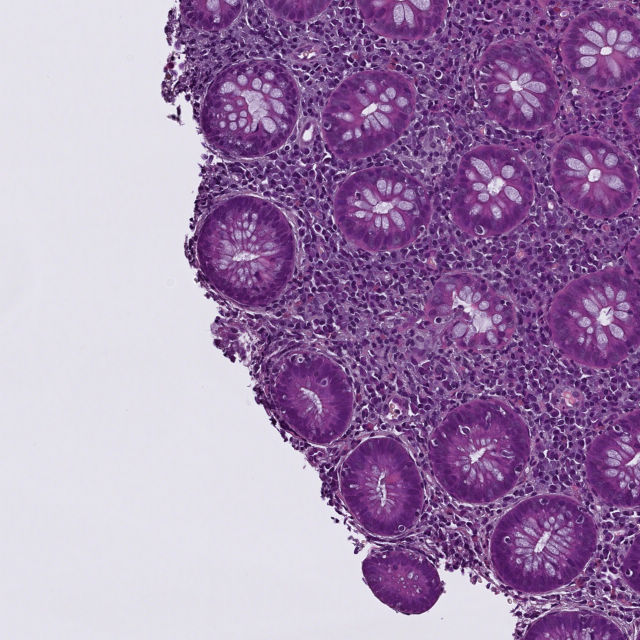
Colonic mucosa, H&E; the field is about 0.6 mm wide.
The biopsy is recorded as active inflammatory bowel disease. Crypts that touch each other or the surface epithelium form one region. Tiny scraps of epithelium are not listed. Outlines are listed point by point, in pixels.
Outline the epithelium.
(180, 10) (193, 27) (216, 32) (234, 21) (244, 0) (180, 0)
(277, 62) (251, 60) (217, 75) (200, 116) (200, 127) (213, 147) (252, 158) (285, 143) (299, 116) (301, 96) (292, 75)
(264, 1) (275, 14) (294, 22) (300, 22) (311, 19) (321, 13) (331, 0)
(407, 80) (389, 71) (364, 71) (339, 87) (323, 113) (325, 138) (336, 154) (361, 157) (404, 132) (416, 106)
(357, 0) (363, 16) (377, 31) (407, 40) (428, 36) (440, 26) (448, 0)
(493, 46) (482, 57) (478, 74) (479, 94) (490, 116) (522, 130) (548, 123) (560, 99) (548, 62) (528, 42)
(596, 9) (572, 24) (562, 49) (571, 73) (590, 88) (612, 90) (639, 77) (639, 23) (615, 9)
(639, 85) (631, 93) (626, 102) (625, 107) (626, 117) (638, 134) (639, 134)
(233, 197) (203, 222) (197, 235) (198, 259) (217, 289) (245, 307) (258, 308) (275, 300) (286, 286) (297, 245) (290, 224) (276, 207) (257, 197)
(348, 179) (337, 193) (333, 212) (339, 227) (360, 246) (382, 251) (407, 245) (429, 221) (432, 202) (427, 189) (410, 174) (373, 168)
(503, 147) (479, 147) (468, 153) (456, 174) (452, 216) (462, 229) (476, 235) (497, 235) (514, 227) (534, 198) (529, 170)
(566, 140) (554, 156) (556, 185) (566, 201) (574, 208) (602, 219) (629, 208) (637, 184) (627, 156) (603, 140) (591, 137)
(303, 354) (287, 363) (278, 378) (275, 398) (301, 435) (315, 443) (328, 443) (344, 432) (351, 419) (351, 384) (329, 359)
(439, 281) (428, 295) (427, 315) (447, 341) (469, 351) (494, 350) (505, 344) (515, 328) (516, 315) (495, 287) (467, 273)
(615, 269) (573, 282) (549, 315) (558, 347) (598, 368) (616, 363) (639, 344) (639, 287)
(368, 440) (345, 462) (341, 492) (352, 514) (366, 529) (388, 537) (412, 526) (423, 503) (424, 489) (403, 446) (390, 438)
(500, 400) (474, 401) (455, 410) (433, 435) (430, 459) (449, 493) (471, 504) (493, 501) (511, 490) (531, 450) (524, 422)
(567, 497) (526, 500) (499, 522) (491, 559) (506, 583) (537, 595) (567, 584) (584, 568) (598, 532) (591, 517)
(639, 411) (619, 420) (591, 446) (587, 480) (596, 494) (622, 508) (639, 507)
(364, 561) (362, 572) (367, 585) (378, 599) (408, 615) (427, 611) (442, 592) (433, 565) (411, 554) (386, 550)
(524, 639) (627, 638) (613, 622) (589, 611) (572, 611) (546, 615) (528, 630)
(638, 536) (624, 561) (622, 567) (622, 574) (628, 585) (639, 593) (639, 536)
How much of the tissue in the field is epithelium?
About 45%.